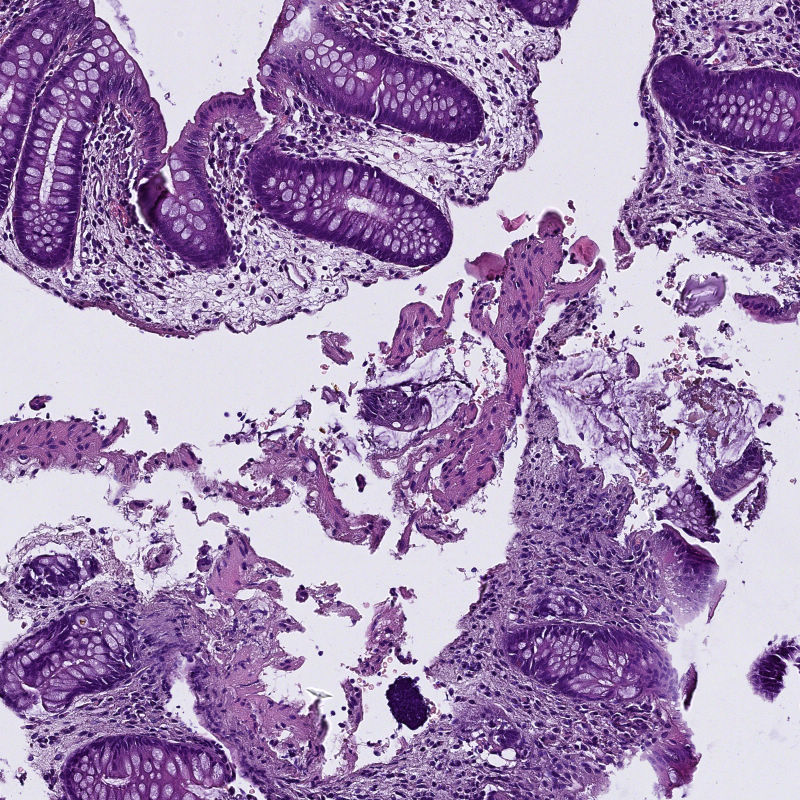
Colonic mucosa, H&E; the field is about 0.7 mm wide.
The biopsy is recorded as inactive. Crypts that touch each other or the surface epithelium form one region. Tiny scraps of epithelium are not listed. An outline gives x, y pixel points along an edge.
Epithelium makes up about 30% of the tissue, in 16 regions, 10 cut by the border.
Epithelium:
(35, 0) (35, 12) (0, 49) (0, 217) (14, 181) (13, 229) (23, 255) (48, 270) (73, 257) (86, 139) (103, 108) (116, 103) (136, 127) (138, 204) (147, 223) (183, 259) (204, 269) (218, 266) (232, 244) (208, 183) (211, 135) (227, 123) (251, 135) (260, 131) (266, 118) (255, 91) (215, 95) (170, 146) (146, 77) (96, 14) (94, 0)
(284, 1) (258, 61) (265, 112) (274, 114) (294, 92) (327, 110) (443, 143) (466, 144) (480, 135) (485, 118) (478, 98) (445, 69) (357, 34) (331, 12) (342, 0)
(495, 0) (515, 9) (533, 26) (546, 30) (562, 27) (572, 18) (579, 0)
(655, 68) (651, 85) (661, 107) (707, 141) (737, 151) (799, 152) (799, 77) (769, 68) (714, 72) (682, 56)
(250, 153) (258, 203) (292, 231) (411, 268) (439, 263) (452, 246) (451, 224) (436, 204) (377, 167) (302, 160) (269, 146)
(758, 176) (752, 186) (756, 202) (778, 219) (799, 228) (799, 165)
(434, 411) (427, 398) (428, 390) (412, 380) (365, 389) (361, 393) (359, 416) (375, 427) (396, 432) (411, 431) (427, 423)
(736, 295) (736, 301) (756, 320) (775, 325) (791, 322) (799, 313) (799, 303) (781, 302) (772, 295) (758, 292) (738, 293)
(694, 481) (673, 492) (656, 512) (662, 528) (647, 543) (657, 557) (675, 618) (681, 624) (691, 622) (706, 605) (709, 608) (706, 623) (709, 623) (727, 582) (716, 579) (718, 567) (710, 554) (686, 539) (689, 536) (709, 541) (718, 517) (714, 503)
(757, 446) (750, 446) (738, 460) (719, 468) (711, 476) (710, 487) (716, 497) (729, 500) (760, 476) (765, 459)
(126, 611) (110, 602) (77, 607) (9, 647) (0, 661) (0, 697) (17, 713) (37, 704) (53, 712) (115, 687) (129, 675) (139, 639)
(100, 566) (93, 556) (85, 552) (74, 556) (69, 553) (42, 554) (25, 568) (24, 582) (40, 594) (56, 595) (92, 577)
(543, 598) (533, 611) (547, 621) (518, 626) (503, 635) (500, 643) (507, 660) (526, 677) (578, 702) (614, 706) (645, 699) (661, 702) (667, 718) (641, 745) (639, 758) (652, 766) (662, 792) (671, 797) (674, 789) (691, 781) (699, 762) (691, 740) (694, 733) (679, 708) (681, 704) (687, 711) (698, 681) (695, 665) (691, 663) (680, 676) (671, 654) (627, 628) (579, 624) (586, 615) (584, 603) (561, 590)
(793, 637) (784, 636) (779, 643) (770, 639) (751, 672) (754, 688) (769, 699) (785, 687) (784, 677) (789, 672) (789, 662) (799, 674) (799, 644)
(60, 775) (72, 799) (209, 799) (197, 791) (225, 787) (232, 769) (204, 744) (133, 733) (105, 736) (79, 748)
(514, 728) (501, 729) (495, 735) (496, 742) (504, 749) (510, 749) (520, 739) (521, 736) (519, 732)